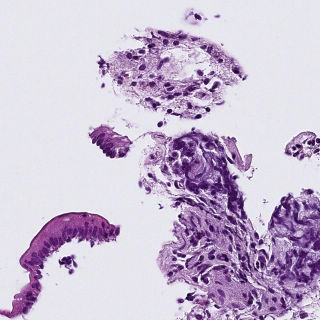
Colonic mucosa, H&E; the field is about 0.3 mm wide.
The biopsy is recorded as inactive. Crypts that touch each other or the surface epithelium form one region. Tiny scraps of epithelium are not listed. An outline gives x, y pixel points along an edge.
Epithelium makes up about 25% of the tissue, in 4 regions, 2 cut by the border.
Epithelium:
(91, 133) (92, 141) (111, 158) (122, 158) (130, 150) (130, 142) (107, 126) (103, 125) (96, 128)
(119, 228) (99, 215) (85, 212) (66, 213) (52, 219) (34, 238) (20, 260) (28, 275) (28, 282) (14, 297) (13, 308) (5, 311) (4, 316) (13, 318) (26, 314) (35, 304) (41, 292) (45, 263) (62, 246) (74, 239) (93, 245) (116, 238)
(176, 142) (171, 161) (185, 188) (194, 193) (226, 196) (233, 206) (239, 206) (242, 195) (233, 185) (228, 161) (217, 144) (205, 136) (190, 136)
(310, 187) (302, 188) (298, 196) (292, 192) (282, 196) (269, 223) (267, 264) (283, 283) (307, 284) (319, 274) (319, 192)